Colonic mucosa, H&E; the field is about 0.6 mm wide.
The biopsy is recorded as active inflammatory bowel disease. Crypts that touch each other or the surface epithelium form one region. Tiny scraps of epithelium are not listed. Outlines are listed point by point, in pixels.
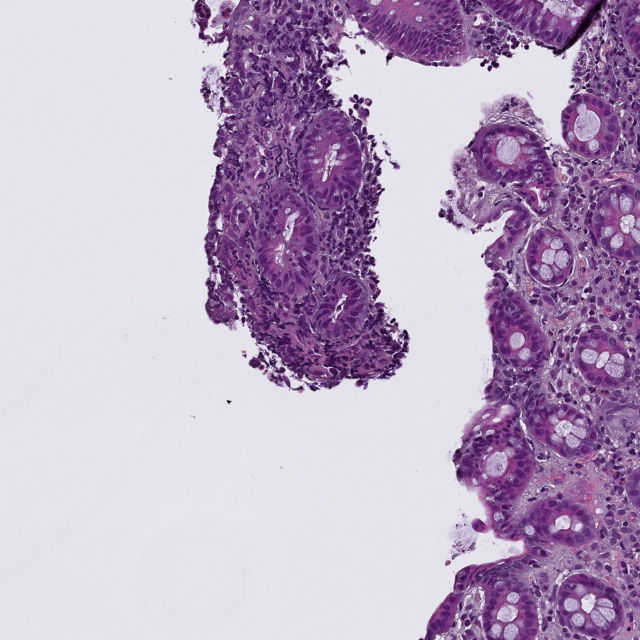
Epithelium makes up about 40% of the tissue, in 13 regions, 6 cut by the border.
Epithelium:
327,111 311,124 300,150 300,179 317,203 338,208 359,188 364,175 363,157 347,119 337,111
347,0 355,19 402,58 454,62 466,52 466,24 456,0
513,123 492,124 483,128 469,147 479,177 492,184 511,184 528,205 526,208 517,201 502,200 479,215 479,221 483,224 504,220 501,235 486,252 487,259 495,267 512,252 527,231 530,213 549,215 560,193 556,172 540,138 529,129
481,0 530,36 566,49 592,28 608,0
575,96 561,115 564,141 573,152 586,158 599,159 610,154 620,138 617,113 597,96
634,0 623,17 622,34 639,60 639,0
280,185 260,201 255,252 272,286 294,296 306,291 318,273 320,241 309,207 290,188
545,227 531,238 526,261 531,276 538,282 559,285 566,281 573,271 575,251 571,241 562,231 554,227
625,184 609,189 598,200 591,233 610,255 629,261 639,258 639,189
336,273 319,289 316,322 327,338 346,342 360,332 369,315 369,298 355,277
507,287 499,286 487,295 494,373 482,393 484,404 452,462 455,479 474,492 485,508 486,518 475,519 471,528 479,534 492,532 500,540 521,542 522,550 507,559 461,570 431,617 424,639 445,635 472,593 484,594 482,620 488,639 534,639 540,622 531,578 544,569 554,548 586,545 597,530 594,503 584,492 550,496 521,507 538,466 522,424 537,441 570,460 598,449 600,425 586,411 557,403 545,393 541,376 550,356 547,338 525,299
585,332 579,338 575,351 575,363 584,377 599,387 616,389 623,386 632,373 632,359 624,345 602,330
571,576 559,589 557,614 560,623 576,633 594,638 613,634 625,619 618,592 596,577 587,574